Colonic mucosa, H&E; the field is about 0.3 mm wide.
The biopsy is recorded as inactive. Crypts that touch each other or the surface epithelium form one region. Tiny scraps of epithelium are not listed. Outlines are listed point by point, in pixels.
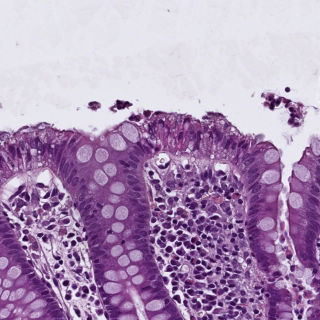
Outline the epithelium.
0,142 0,319 67,319 56,293 27,258 3,208 3,193 12,179 44,171 60,180 79,214 107,318 184,319 156,262 146,183 148,163 173,155 225,166 241,177 248,241 264,278 267,319 296,319 280,256 286,237 313,289 306,319 319,319 319,137 293,166 287,185 281,153 271,142 226,121 194,120 184,114 132,118 99,136 38,122
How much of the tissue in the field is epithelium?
About 55%.